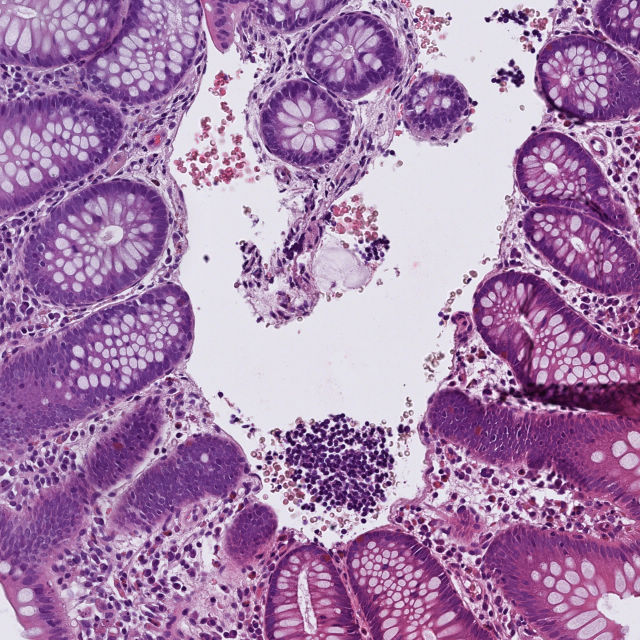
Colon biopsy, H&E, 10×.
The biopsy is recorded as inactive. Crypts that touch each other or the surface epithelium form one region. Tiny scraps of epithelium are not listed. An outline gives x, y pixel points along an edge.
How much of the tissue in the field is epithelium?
About 55%.
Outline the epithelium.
121,115 66,92 0,102 0,214 32,206 102,165 124,134
0,65 50,69 83,62 95,90 141,106 179,86 205,27 223,54 235,41 240,14 288,34 345,0 129,0 126,11 123,0 0,0
285,82 272,94 260,117 260,133 267,148 275,156 302,168 333,162 349,143 350,117 316,85 302,80
363,12 329,23 312,39 305,55 307,72 349,99 389,84 403,70 402,53 386,24
451,75 424,75 403,97 403,122 413,135 424,139 444,133 458,122 467,108 466,91
537,57 538,93 552,110 581,123 605,123 639,109 639,69 609,44 568,34
600,0 594,11 601,28 616,43 639,52 639,0
160,193 127,179 77,193 27,240 22,255 25,279 39,295 67,307 95,303 130,288 155,266 166,246 169,212
533,135 514,162 517,185 536,204 525,216 526,239 554,268 589,289 639,294 639,256 615,231 631,221 601,168 563,133
188,294 161,285 0,364 0,457 142,391 179,364 195,334
495,274 473,297 484,342 530,397 589,413 522,411 445,389 428,410 429,423 476,459 554,470 623,513 629,523 613,540 514,525 494,539 484,561 545,639 624,639 598,602 610,594 639,597 639,352 595,329 541,278
155,399 135,407 102,435 66,483 21,512 0,504 0,584 28,639 78,639 51,566 81,529 91,506 129,477 151,450 165,422
240,447 213,434 183,443 118,500 110,516 110,531 132,538 147,535 185,506 233,490 247,465
266,505 255,504 246,508 226,531 224,549 238,564 252,561 275,535 277,519
288,551 268,582 267,639 363,639 340,571 328,552 315,543
348,546 349,584 372,639 496,639 413,536 378,528